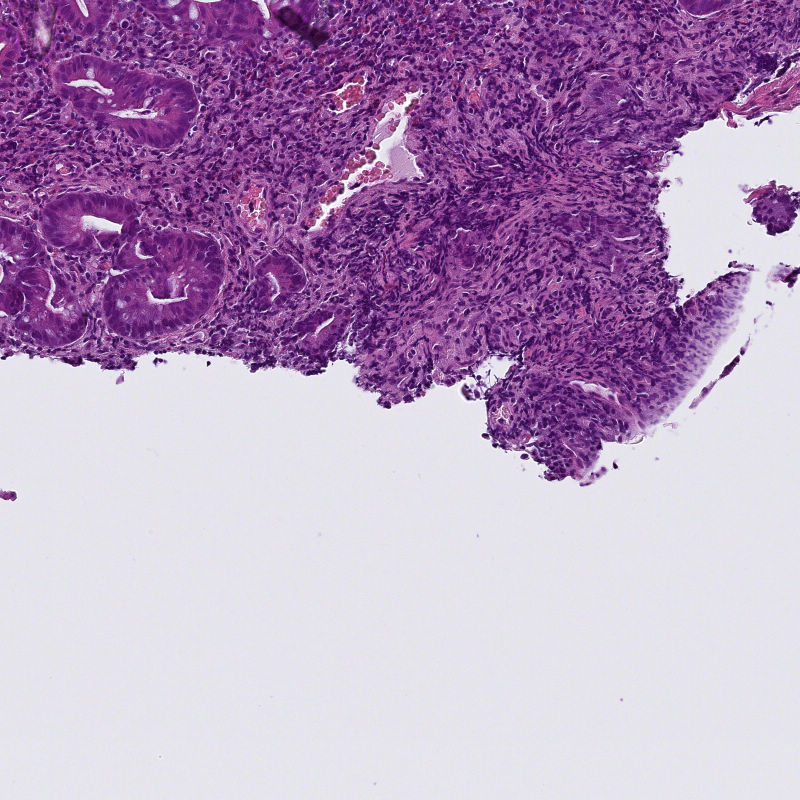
Colon biopsy, H&E, 10×.
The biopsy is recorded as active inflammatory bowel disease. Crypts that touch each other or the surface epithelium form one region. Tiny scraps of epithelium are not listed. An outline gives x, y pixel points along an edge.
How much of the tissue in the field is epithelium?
About 15%.
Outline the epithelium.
0,22 0,89 7,86 24,43 19,32
49,0 56,13 84,36 102,29 113,11 111,0
55,73 63,99 79,113 141,145 159,149 175,145 189,131 198,111 191,84 172,76 150,75 89,55 63,63
138,0 169,30 206,48 250,36 270,42 288,34 312,38 318,28 318,0 263,0 267,14 254,0
612,78 597,81 589,89 583,102 585,114 596,126 608,123 615,115 616,107 624,95 624,87
679,0 686,10 698,16 727,8 743,0
0,218 0,311 39,345 54,348 77,340 88,320 65,279 50,275 51,264 38,238
44,210 43,233 65,251 76,254 121,246 120,273 103,293 104,316 116,333 136,340 161,337 196,322 211,308 226,274 220,248 211,238 157,233 138,223 136,206 121,195 71,193
292,259 275,254 257,267 251,295 256,309 263,311 281,307 303,288 305,276
769,187 753,194 752,207 756,220 764,225 767,233 772,236 783,233 792,226 797,206 785,191
348,309 339,305 326,306 295,326 295,334 304,356 316,360 342,340 351,320